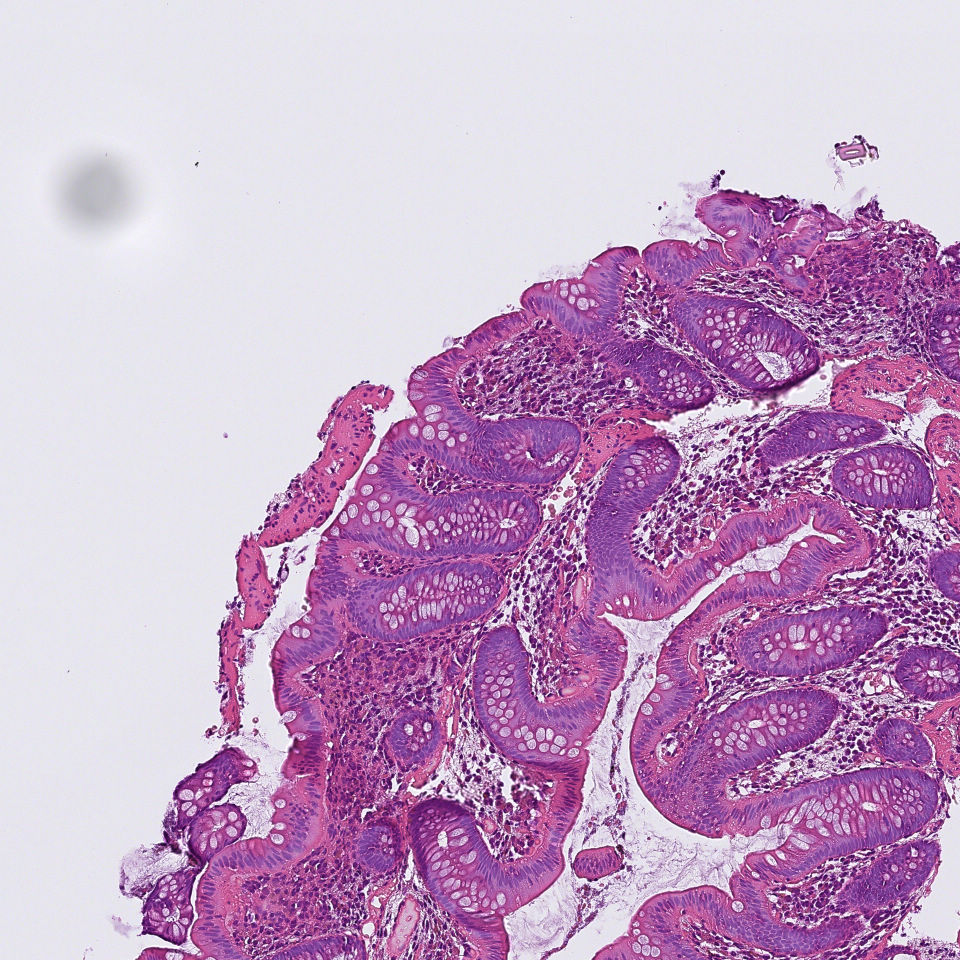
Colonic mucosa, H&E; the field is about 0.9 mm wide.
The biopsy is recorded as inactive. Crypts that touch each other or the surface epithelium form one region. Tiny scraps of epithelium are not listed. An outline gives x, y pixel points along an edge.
Epithelium:
840,220 819,206 786,233 772,220 796,212 793,199 720,190 696,208 710,238 609,248 578,277 533,285 516,310 488,320 413,372 406,397 414,414 389,429 322,534 306,586 308,608 271,652 275,707 292,739 270,798 271,828 264,836 248,836 246,815 227,799 258,772 244,752 225,749 185,778 173,800 187,863 149,888 142,910 146,933 172,946 150,947 135,959 370,959 363,940 345,934 256,958 235,942 228,914 241,877 289,867 324,833 327,728 303,672 337,650 346,621 375,640 400,643 480,619 501,602 505,578 481,561 435,559 509,555 542,528 538,501 523,491 431,494 411,478 412,461 426,458 472,479 541,487 562,480 578,460 583,434 570,421 529,415 493,421 469,413 457,397 461,369 546,321 597,342 603,361 664,408 701,409 719,393 700,369 658,344 616,335 628,280 643,274 678,287 716,270 765,266 805,291 814,286 808,260 843,229; excluding 357,556 360,552 381,550 401,558 423,560 424,563 396,576 367,575 359,569
669,307 670,318 689,343 759,398 788,392 822,366 820,353 804,333 761,304 693,292
945,301 933,311 926,328 926,343 938,369 959,384 959,302
847,511 805,495 732,518 707,548 658,573 636,551 634,535 640,518 676,479 681,455 667,438 652,433 632,440 615,456 585,523 589,584 565,634 571,658 582,665 580,687 566,698 541,701 534,693 523,639 506,625 486,635 473,665 474,712 485,735 503,756 544,774 551,784 540,845 528,857 505,863 490,852 473,813 455,801 431,798 408,815 417,872 440,908 469,934 476,959 508,959 506,918 567,869 596,881 624,870 630,858 621,845 576,853 570,846 563,852 583,805 589,744 629,657 623,631 604,615 642,622 669,618 732,568 737,572 662,643 655,685 639,705 630,733 630,761 644,796 676,825 711,839 749,838 777,829 778,844 751,853 727,890 702,885 655,895 639,909 627,933 593,959 712,959 686,936 683,924 691,921 782,957 817,954 852,936 847,918 814,928 783,921 771,894 778,884 796,881 826,861 909,837 934,817 941,786 922,768 933,753 918,726 894,717 876,730 871,743 878,755 898,766 733,796 730,787 737,777 812,744 839,714 840,704 829,692 779,689 730,704 701,725 674,759 663,763 658,744 701,698 692,646 712,624 746,605 800,597 828,574 863,559 865,539; excluding 815,531 814,534 807,535 802,540 794,543 786,557 771,570 749,570 739,565 750,554 763,548 777,545 805,526 810,526
756,454 763,468 775,468 800,458 848,450 832,469 832,482 844,497 883,511 919,511 934,501 935,484 926,464 909,448 883,443 887,430 873,417 830,409 804,411 776,430
888,624 882,614 857,605 763,616 740,634 736,651 757,673 800,679 848,665 884,636
948,549 931,559 930,573 939,591 959,603 959,549
430,709 412,709 397,718 387,734 391,750 408,766 433,761 444,749 448,736 446,725 440,715
903,655 894,677 908,694 932,703 942,703 959,695 958,656 932,645 914,647
381,817 371,821 356,841 356,858 367,869 385,874 396,869 405,858 404,837 396,821
939,845 920,839 895,849 856,876 840,894 839,905 849,912 865,913 905,899 933,871 941,852
Epithelium makes up about 50% of the tissue, in 11 regions, 5 cut by the border.